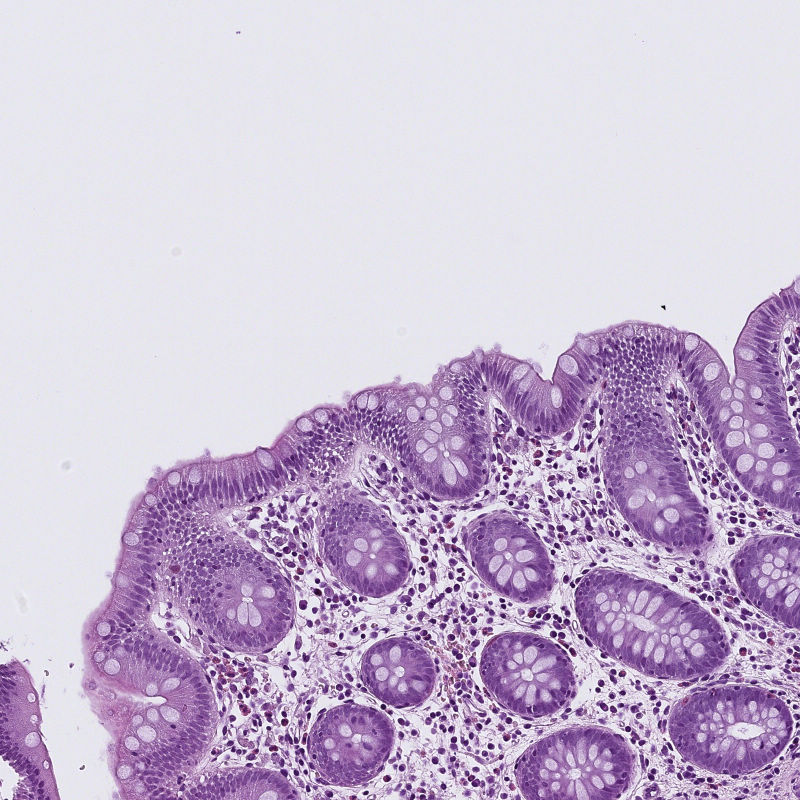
Colonic mucosa, H&E; the field is about 0.7 mm wide.
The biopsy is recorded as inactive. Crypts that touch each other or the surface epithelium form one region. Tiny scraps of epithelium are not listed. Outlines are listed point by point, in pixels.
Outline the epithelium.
799,282 750,315 733,349 733,374 697,334 628,321 577,339 549,379 525,360 478,350 453,360 429,387 370,387 343,404 308,411 269,447 179,464 150,479 122,533 112,590 83,630 82,686 113,737 121,799 302,799 264,768 218,768 184,784 212,743 215,699 198,663 150,618 157,602 170,602 237,652 280,642 296,615 291,583 231,534 227,512 295,483 332,486 352,470 359,446 374,448 438,497 463,500 488,482 491,399 552,437 573,427 600,389 610,495 639,535 687,554 707,548 715,533 661,403 671,377 679,376 743,487 799,514 799,443 780,376 783,332 799,324
336,494 321,507 317,521 327,566 360,594 376,599 392,594 411,568 404,537 371,500 354,492
373,645 361,661 361,678 370,691 393,706 407,708 423,703 437,678 429,654 403,637
473,523 466,543 483,580 497,593 522,603 538,604 546,599 556,571 539,538 511,516 489,515
497,635 481,654 480,675 488,689 523,716 553,715 567,702 574,684 574,669 565,652 539,635
580,582 574,609 585,633 600,649 646,676 700,677 720,668 730,655 719,622 662,584 608,568 594,570
754,539 733,559 735,579 753,605 799,630 799,539 788,535
12,659 0,666 0,755 19,777 12,799 61,799 39,697 26,667
344,704 330,709 313,726 311,756 334,784 352,788 374,777 393,748 395,734 378,710
630,748 618,734 596,726 563,729 518,759 517,782 526,799 616,799 634,771
682,699 669,720 670,738 686,760 713,773 736,777 756,770 791,739 788,707 761,688 720,687
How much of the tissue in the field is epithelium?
About 55%.